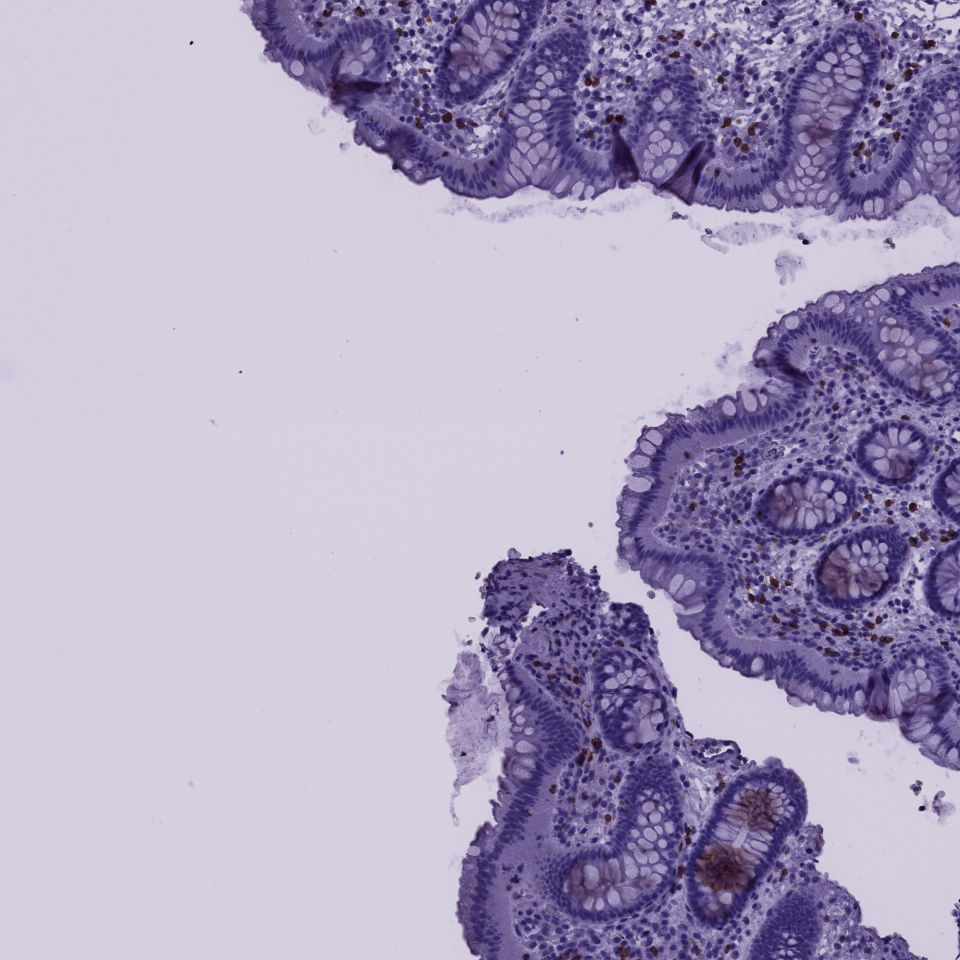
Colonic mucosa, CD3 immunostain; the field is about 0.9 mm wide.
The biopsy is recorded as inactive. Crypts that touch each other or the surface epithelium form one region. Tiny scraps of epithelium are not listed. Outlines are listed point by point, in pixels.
Epithelium:
(241, 0) (267, 59) (304, 89) (327, 96) (353, 124) (356, 144) (419, 187) (438, 182) (474, 201) (535, 189) (557, 201) (588, 202) (646, 184) (687, 206) (750, 215) (811, 210) (839, 224) (886, 222) (931, 198) (959, 219) (959, 69) (923, 87) (886, 167) (864, 176) (852, 164) (855, 131) (882, 67) (879, 37) (867, 23) (837, 27) (796, 74) (779, 141) (766, 159) (728, 169) (697, 131) (702, 89) (696, 72) (680, 64) (652, 79) (610, 151) (588, 150) (576, 128) (576, 93) (592, 53) (581, 24) (555, 29) (519, 69) (495, 149) (462, 157) (378, 106) (392, 55) (380, 22) (353, 19) (317, 39) (292, 0)
(546, 0) (477, 0) (442, 48) (436, 97) (460, 105) (496, 86) (526, 47)
(898, 274) (865, 289) (834, 289) (786, 313) (768, 327) (752, 354) (750, 367) (758, 383) (644, 427) (627, 458) (629, 474) (616, 503) (616, 558) (678, 608) (679, 628) (722, 668) (773, 683) (801, 707) (896, 722) (903, 739) (924, 758) (959, 773) (959, 721) (953, 713) (958, 693) (951, 664) (939, 648) (915, 645) (878, 670) (856, 672) (831, 666) (799, 644) (742, 636) (727, 616) (730, 574) (724, 562) (704, 551) (671, 547) (656, 535) (686, 467) (711, 450) (795, 419) (810, 398) (806, 363) (818, 347) (855, 353) (889, 388) (918, 404) (947, 408) (959, 402) (959, 347) (929, 314) (959, 305) (959, 261)
(855, 487) (840, 475) (802, 469) (776, 480) (756, 503) (755, 516) (777, 535) (818, 537) (843, 525) (855, 513)
(880, 422) (859, 438) (856, 462) (865, 475) (886, 486) (906, 484) (927, 465) (931, 453) (929, 439) (917, 425) (908, 421)
(959, 457) (953, 460) (944, 469) (935, 483) (932, 493) (933, 501) (937, 508) (957, 524) (959, 524)
(894, 527) (877, 526) (831, 544) (814, 569) (819, 601) (833, 610) (849, 611) (884, 598) (901, 580) (907, 565) (909, 545)
(959, 541) (936, 556) (924, 582) (926, 600) (942, 619) (959, 618)
(647, 659) (611, 649) (591, 667) (593, 710) (607, 742) (646, 757) (621, 789) (610, 840) (578, 849) (555, 841) (553, 796) (581, 749) (580, 727) (513, 654) (491, 662) (506, 705) (493, 821) (478, 829) (461, 863) (455, 913) (478, 959) (531, 959) (515, 934) (510, 883) (521, 881) (550, 909) (588, 925) (636, 915) (674, 884) (687, 799) (675, 764) (658, 753) (671, 712)
(781, 766) (730, 783) (687, 860) (687, 900) (706, 927) (722, 927) (747, 908) (807, 816) (801, 781)
(818, 888) (802, 886) (781, 897) (766, 913) (744, 959) (815, 959) (824, 936)
Epithelium makes up about 55% of the tissue, in 11 regions, 7 cut by the border.